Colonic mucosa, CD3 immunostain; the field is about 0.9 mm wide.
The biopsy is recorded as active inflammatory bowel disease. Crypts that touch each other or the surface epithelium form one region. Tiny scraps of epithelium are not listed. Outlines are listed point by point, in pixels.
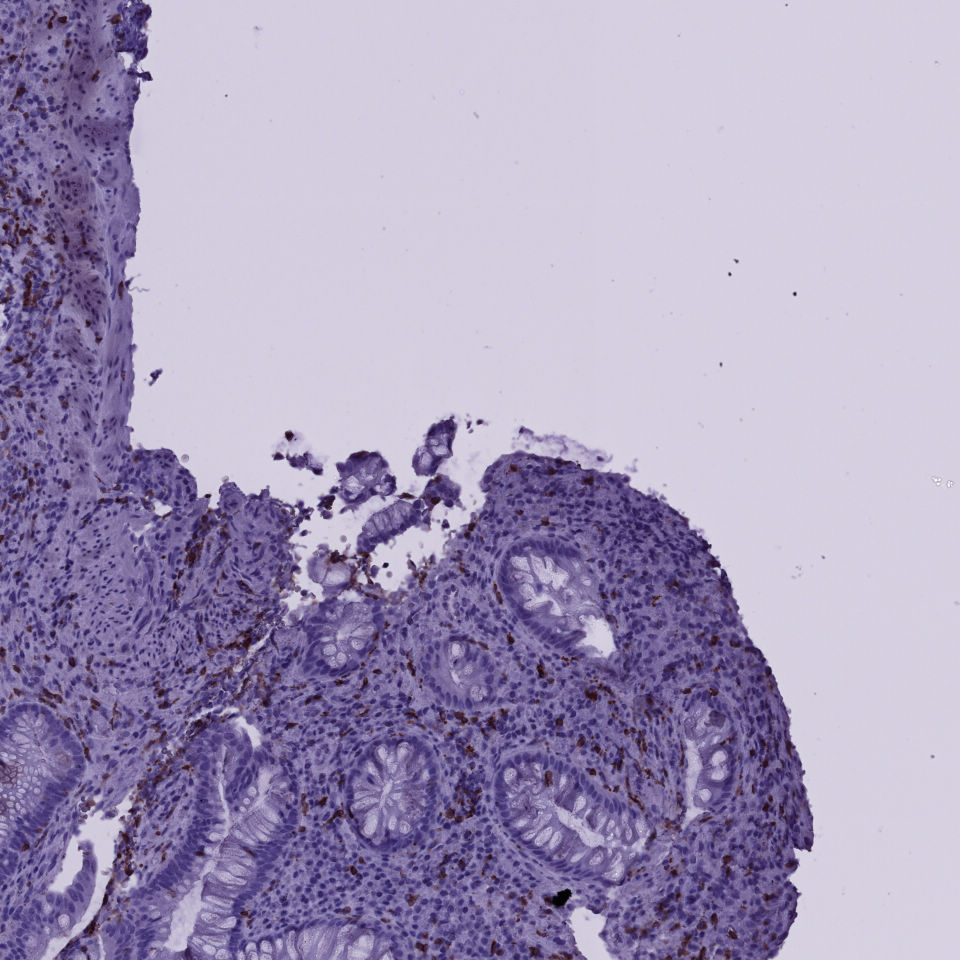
Epithelium:
(454, 419) (434, 423) (413, 454) (411, 467) (415, 474) (429, 480) (419, 494) (398, 493) (398, 479) (378, 451) (353, 453) (337, 466) (336, 491) (342, 504) (351, 512) (362, 506) (373, 508) (355, 541) (355, 552) (361, 560) (368, 560) (380, 546) (421, 526) (438, 506) (453, 509) (461, 503) (462, 490) (442, 472) (455, 455) (459, 427)
(331, 548) (316, 551) (306, 566) (322, 592) (302, 619) (300, 671) (308, 679) (337, 679) (359, 671) (377, 652) (387, 624) (383, 599) (361, 585) (359, 566)
(413, 646) (417, 679) (438, 701) (462, 711) (496, 703) (497, 666) (468, 637) (427, 638)
(510, 545) (499, 562) (496, 581) (521, 626) (587, 672) (611, 674) (615, 669) (612, 657) (588, 642) (598, 623) (609, 630) (613, 641) (619, 639) (619, 622) (608, 590) (590, 556) (556, 536) (529, 536)
(379, 921) (352, 916) (247, 934) (251, 908) (301, 824) (302, 790) (286, 756) (219, 719) (190, 743) (194, 787) (183, 838) (100, 931) (76, 932) (98, 888) (99, 860) (86, 840) (72, 881) (62, 890) (40, 887) (0, 942) (0, 959) (45, 959) (63, 940) (54, 959) (406, 959)
(35, 703) (18, 705) (0, 721) (0, 896) (85, 772) (84, 752) (70, 730)
(416, 735) (374, 740) (345, 781) (349, 825) (378, 853) (420, 846) (436, 820) (442, 794) (440, 767) (431, 748)
(495, 773) (495, 810) (503, 827) (557, 873) (616, 888) (666, 852) (657, 817) (610, 794) (563, 759) (523, 751) (504, 760)
(704, 690) (691, 694) (674, 716) (669, 758) (681, 793) (695, 807) (714, 810) (735, 787) (741, 738) (728, 701)
Epithelium makes up about 25% of the tissue, in 9 regions, 2 cut by the border.